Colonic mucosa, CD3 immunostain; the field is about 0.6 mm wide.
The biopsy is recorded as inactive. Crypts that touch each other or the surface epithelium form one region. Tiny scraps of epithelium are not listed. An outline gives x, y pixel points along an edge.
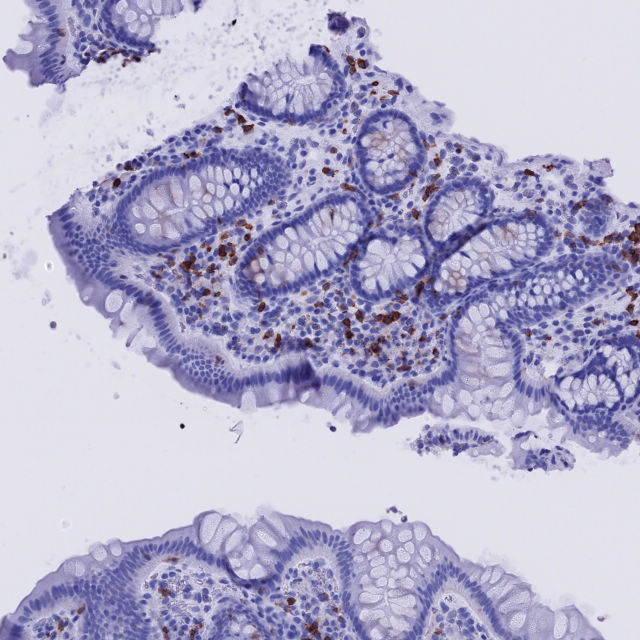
Epithelium:
(24, 0) (35, 19) (28, 23) (30, 30) (19, 37) (32, 48) (26, 53) (18, 53) (11, 49) (5, 58) (5, 63) (11, 70) (26, 73) (28, 84) (32, 88) (51, 84) (58, 92) (65, 92) (66, 84) (81, 74) (68, 61) (64, 0)
(101, 18) (116, 41) (152, 49) (156, 46) (155, 29) (162, 18) (181, 13) (185, 8) (184, 0) (195, 10) (208, 0) (108, 0)
(346, 79) (328, 50) (312, 45) (307, 53) (311, 64) (305, 61) (299, 66) (289, 58) (281, 60) (273, 70) (248, 77) (237, 96) (244, 109) (270, 121) (314, 124) (338, 106) (346, 93)
(395, 109) (370, 115) (355, 140) (362, 182) (379, 195) (403, 190) (427, 161) (427, 146) (416, 124)
(48, 215) (48, 232) (82, 301) (118, 331) (128, 324) (119, 310) (110, 312) (105, 303) (110, 293) (120, 291) (123, 302) (131, 305) (129, 316) (156, 340) (153, 347) (141, 349) (192, 393) (236, 408) (249, 393) (257, 408) (302, 404) (335, 416) (349, 406) (345, 417) (352, 430) (369, 434) (425, 411) (446, 420) (468, 411) (459, 402) (461, 390) (472, 393) (512, 383) (515, 409) (526, 415) (548, 409) (552, 429) (565, 426) (568, 439) (595, 453) (607, 451) (616, 457) (635, 439) (635, 431) (620, 413) (639, 397) (639, 336) (604, 337) (584, 367) (536, 380) (527, 374) (518, 332) (524, 325) (583, 306) (609, 282) (627, 277) (627, 269) (596, 254) (563, 258) (499, 283) (546, 256) (557, 234) (550, 221) (534, 211) (485, 221) (494, 194) (479, 178) (462, 178) (433, 196) (421, 226) (375, 230) (373, 213) (363, 200) (348, 193) (330, 194) (264, 232) (236, 270) (233, 290) (241, 299) (293, 294) (346, 267) (352, 288) (368, 301) (400, 295) (422, 278) (427, 279) (425, 295) (434, 307) (464, 299) (451, 318) (443, 368) (427, 379) (383, 391) (301, 359) (235, 369) (217, 344) (186, 338) (166, 303) (125, 272) (132, 262) (173, 252) (277, 198) (288, 186) (291, 172) (283, 159) (268, 151) (223, 148) (157, 169) (109, 214) (90, 214) (75, 191); excluding (375, 240) (379, 240) (384, 246) (388, 245) (396, 259) (392, 265) (392, 273) (388, 277) (389, 288) (387, 290) (382, 288) (378, 279) (378, 275) (385, 271) (384, 261) (378, 255) (368, 251) (369, 244); excluding (477, 216) (476, 219) (472, 223) (464, 225) (460, 230) (453, 232) (449, 230) (450, 223) (449, 212) (450, 211) (461, 209) (464, 212) (469, 214) (474, 214)
(608, 194) (599, 194) (586, 201) (582, 206) (579, 220) (585, 231) (592, 236) (604, 234) (613, 219) (615, 201)
(411, 445) (412, 449) (420, 454) (432, 451) (435, 447) (452, 449) (455, 455) (468, 451) (472, 457) (487, 454) (499, 456) (502, 453) (500, 445) (491, 435) (486, 435) (477, 428) (451, 430) (446, 425) (444, 427) (427, 425) (424, 428) (425, 437)
(512, 439) (514, 449) (510, 455) (514, 461) (513, 467) (515, 469) (531, 471) (541, 468) (547, 471) (554, 469) (562, 470) (565, 468) (571, 469) (573, 467) (575, 460) (573, 455) (560, 446) (557, 446) (552, 450) (543, 448) (524, 450) (521, 447) (521, 444) (528, 439) (528, 432) (520, 432)
(0, 622) (0, 639) (30, 639) (35, 621) (73, 607) (82, 639) (157, 639) (140, 590) (159, 564) (202, 567) (263, 593) (279, 585) (297, 561) (324, 557) (335, 568) (343, 610) (360, 639) (421, 637) (437, 600) (450, 592) (463, 597) (501, 639) (606, 639) (571, 606) (561, 610) (566, 629) (557, 638) (556, 613) (534, 600) (529, 584) (499, 565) (462, 559) (424, 523) (363, 520) (343, 531) (281, 513) (238, 525) (216, 551) (202, 540) (204, 513) (162, 536) (100, 544) (49, 573); excluding (415, 598) (416, 603) (413, 608) (415, 614) (413, 616) (408, 616) (405, 614) (395, 614) (390, 607) (389, 600) (392, 598) (402, 598) (410, 595)
(208, 638) (271, 639) (265, 624) (251, 608) (241, 602) (221, 607) (216, 612)
Epithelium makes up about 55% of the tissue, in 10 regions, 5 cut by the border.